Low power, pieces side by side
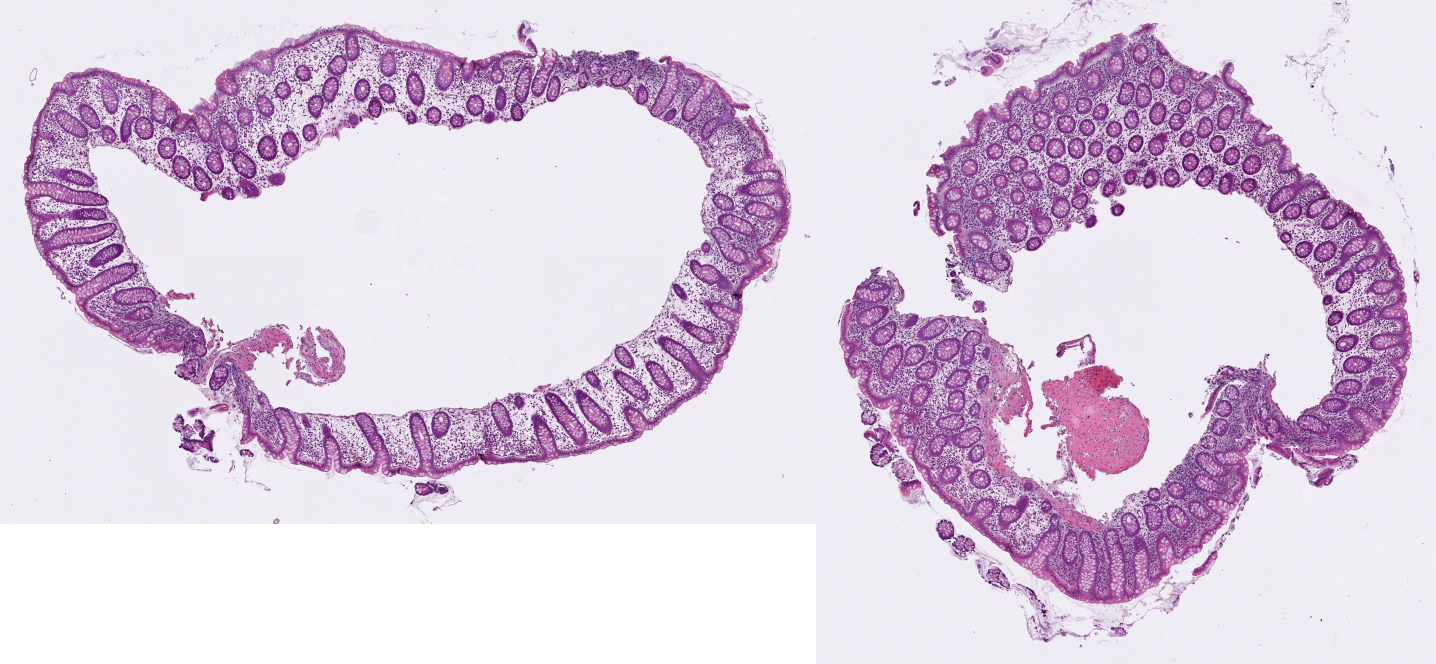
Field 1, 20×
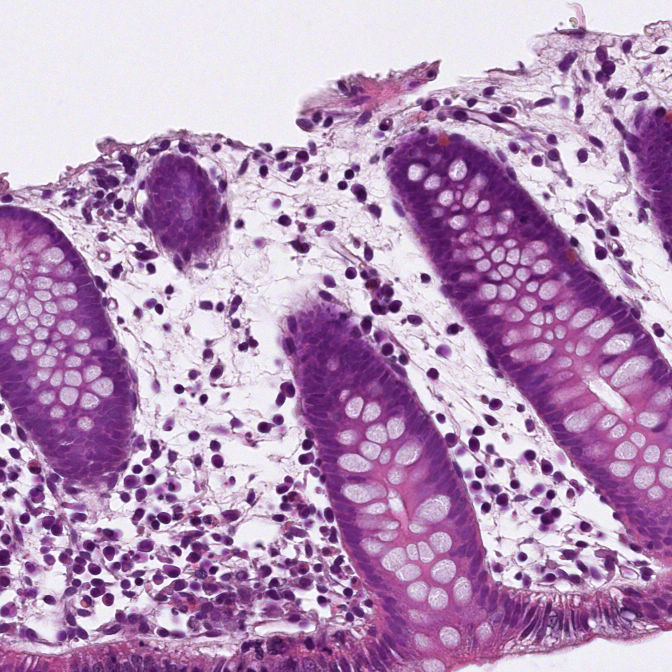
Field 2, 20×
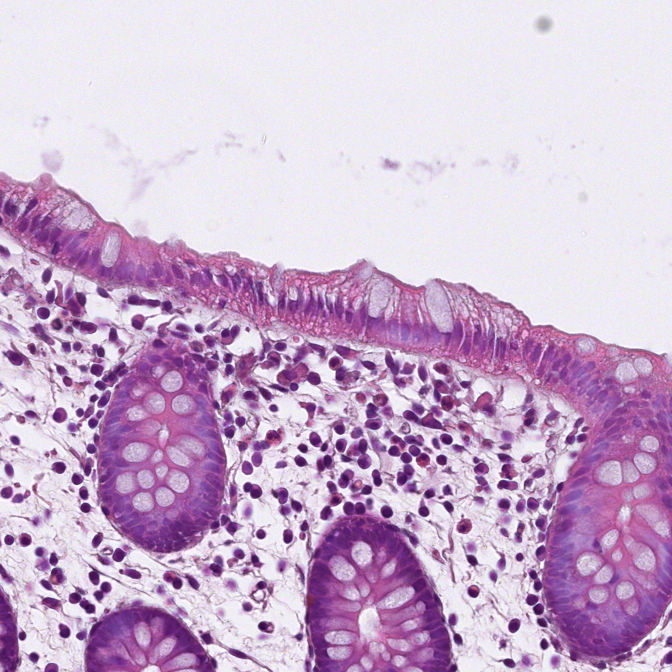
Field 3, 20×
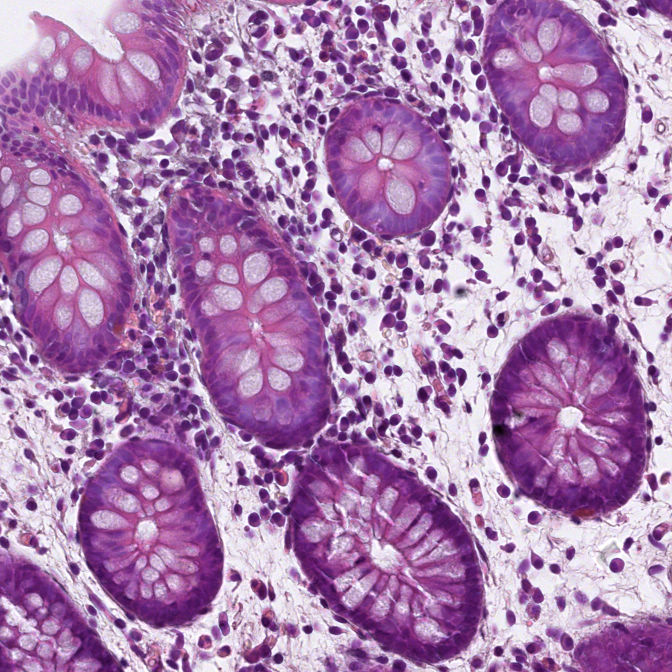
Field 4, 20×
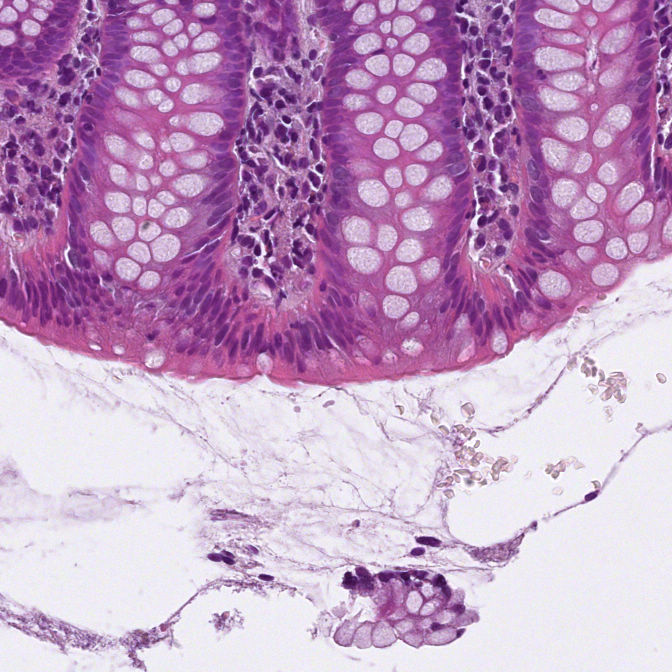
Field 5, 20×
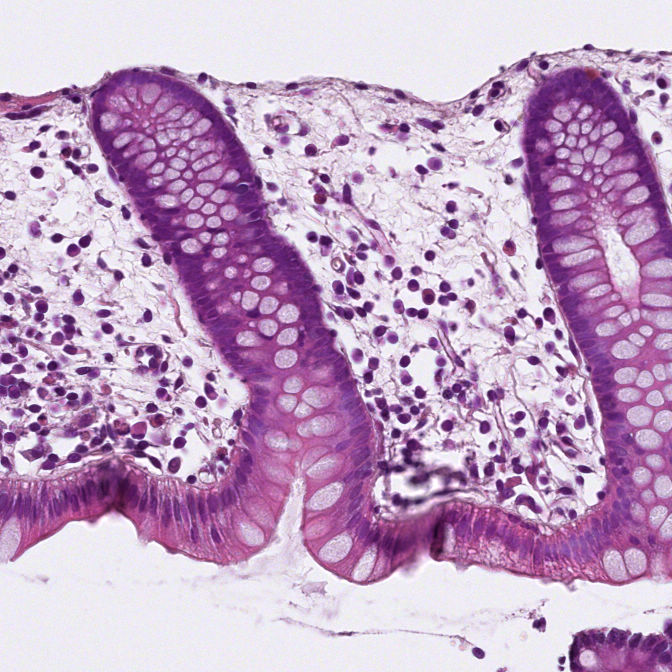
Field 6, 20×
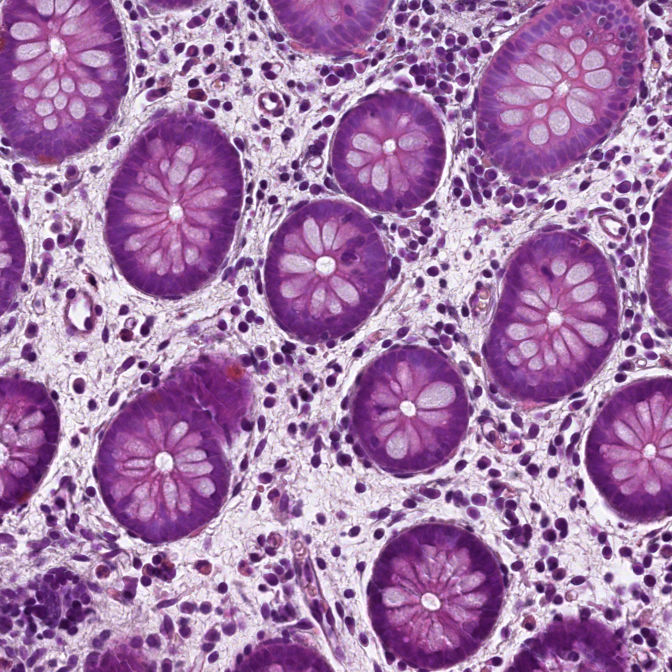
Endoscopic colon biopsy, H&E.
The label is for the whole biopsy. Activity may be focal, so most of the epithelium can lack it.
No active colitis: no neutrophils within the epithelium.